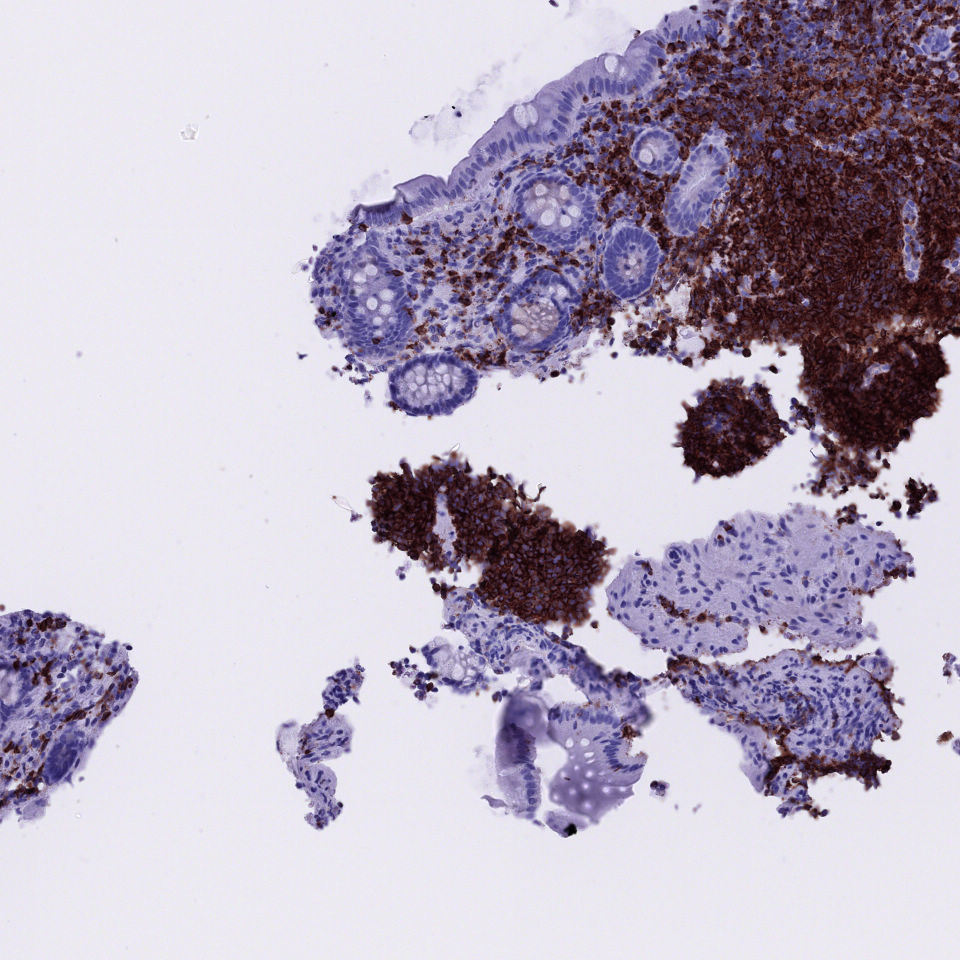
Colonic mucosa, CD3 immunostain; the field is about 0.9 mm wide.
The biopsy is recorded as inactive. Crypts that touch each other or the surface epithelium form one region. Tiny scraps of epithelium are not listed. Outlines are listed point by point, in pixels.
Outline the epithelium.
(734, 0) (699, 0) (696, 6) (666, 14) (656, 27) (638, 34) (624, 52) (605, 52) (548, 83) (531, 99) (511, 106) (446, 178) (423, 174) (401, 184) (392, 199) (357, 207) (350, 220) (364, 230) (365, 240) (339, 264) (337, 291) (345, 307) (348, 348) (362, 358) (379, 360) (393, 356) (411, 338) (415, 315) (405, 282) (383, 253) (389, 232) (477, 196) (489, 185) (495, 169) (524, 150) (565, 139) (580, 105) (642, 91) (669, 54) (713, 42)
(513, 193) (516, 217) (536, 239) (547, 245) (574, 244) (588, 235) (595, 224) (593, 199) (566, 177) (538, 175)
(631, 227) (617, 233) (604, 256) (607, 284) (623, 298) (637, 296) (646, 290) (658, 266) (659, 253) (653, 238) (641, 229)
(654, 129) (645, 133) (637, 141) (633, 158) (644, 170) (661, 172) (672, 166) (680, 155) (680, 149) (672, 136) (662, 130)
(713, 144) (700, 146) (666, 193) (662, 216) (674, 234) (690, 236) (697, 231) (727, 181) (727, 158)
(476, 374) (458, 357) (421, 354) (392, 372) (388, 381) (390, 400) (394, 407) (409, 415) (447, 415) (471, 398) (477, 384)
(561, 274) (542, 267) (503, 299) (496, 320) (513, 350) (542, 353) (564, 334) (569, 308) (577, 301) (577, 291)
(420, 650) (429, 667) (429, 676) (460, 695) (476, 693) (489, 682) (485, 660) (479, 651) (455, 647) (440, 638)
(19, 661) (0, 662) (0, 731) (29, 703) (35, 686) (31, 672)
(83, 727) (74, 725) (67, 728) (49, 751) (43, 767) (43, 779) (49, 786) (61, 783) (84, 752) (86, 732)
(505, 705) (496, 741) (496, 772) (504, 805) (514, 815) (536, 819) (542, 795) (535, 761) (538, 749) (551, 744) (566, 753) (566, 762) (549, 784) (548, 800) (557, 808) (544, 812) (543, 828) (562, 838) (597, 826) (634, 795) (633, 786) (649, 755) (644, 750) (631, 753) (633, 745) (619, 716) (601, 707) (547, 705) (519, 696)
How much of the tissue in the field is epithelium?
About 15%.